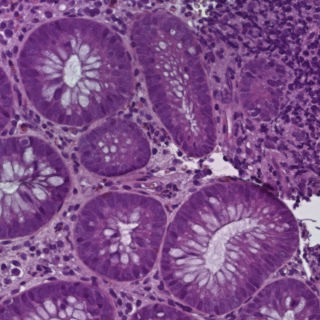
Colon biopsy, H&E, 10×.
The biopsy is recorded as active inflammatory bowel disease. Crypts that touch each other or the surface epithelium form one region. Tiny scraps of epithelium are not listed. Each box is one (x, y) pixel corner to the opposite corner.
Epithelium:
(0, 66) to (15, 132)
(18, 18) to (135, 128)
(79, 119) to (151, 178)
(131, 12) to (219, 158)
(238, 58) to (287, 120)
(0, 136) to (73, 240)
(73, 177) to (319, 319)
(0, 281) to (116, 319)
(131, 304) to (197, 319)
Epithelium makes up about 55% of the tissue, in 9 regions, 5 cut by the border.